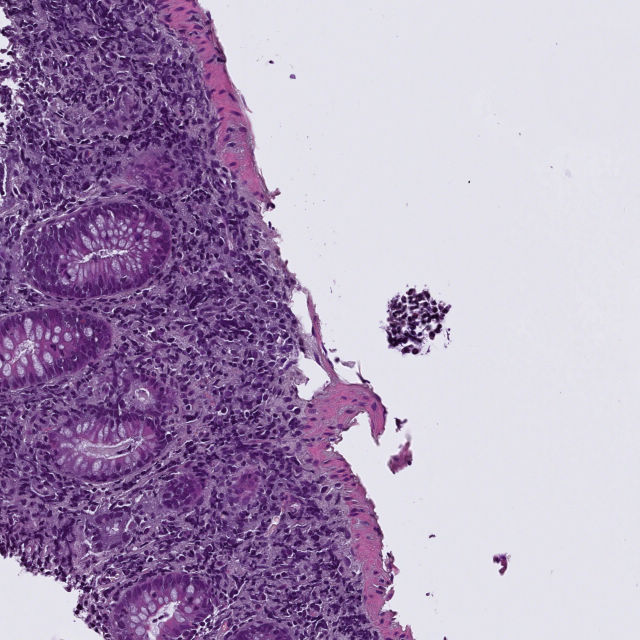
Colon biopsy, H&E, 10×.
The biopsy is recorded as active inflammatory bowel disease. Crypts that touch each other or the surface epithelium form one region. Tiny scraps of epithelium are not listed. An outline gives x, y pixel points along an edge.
Epithelium makes up about 20% of the tissue, in 7 regions, 3 cut by the border.
Epithelium:
(170, 229) (141, 204) (101, 202) (30, 233) (21, 263) (36, 287) (58, 297) (127, 293) (162, 270) (172, 246)
(112, 329) (101, 318) (65, 308) (9, 316) (0, 322) (0, 389) (42, 385) (82, 370) (110, 348)
(174, 398) (154, 376) (132, 371) (107, 402) (77, 408) (58, 422) (42, 448) (61, 474) (99, 485) (138, 473) (171, 441)
(121, 510) (96, 514) (86, 523) (87, 535) (98, 551) (121, 547) (129, 539) (129, 521)
(206, 473) (198, 467) (174, 476) (161, 490) (161, 500) (165, 507) (180, 511) (197, 501) (208, 480)
(214, 591) (198, 576) (180, 572) (144, 581) (115, 606) (112, 633) (116, 639) (190, 637) (213, 611)
(293, 639) (289, 630) (268, 622) (248, 625) (230, 639)